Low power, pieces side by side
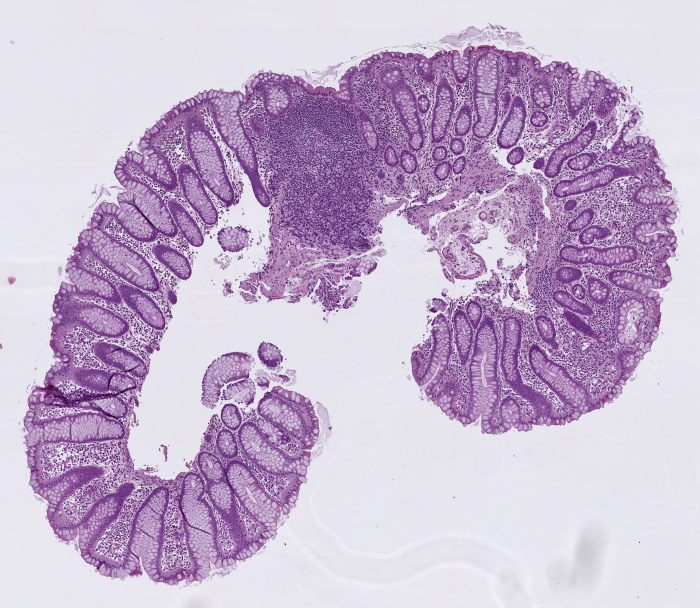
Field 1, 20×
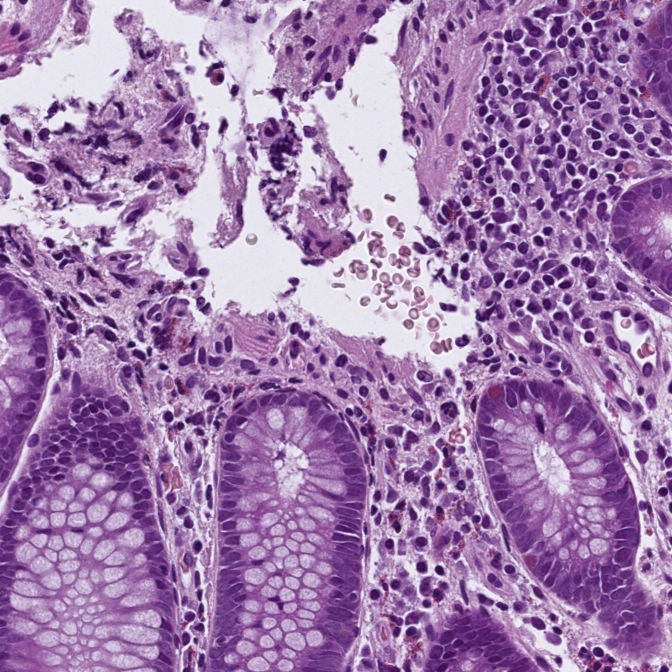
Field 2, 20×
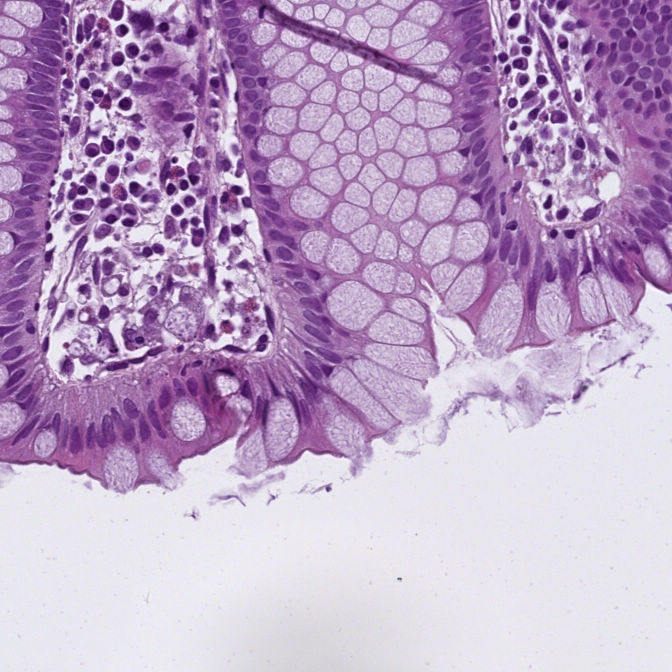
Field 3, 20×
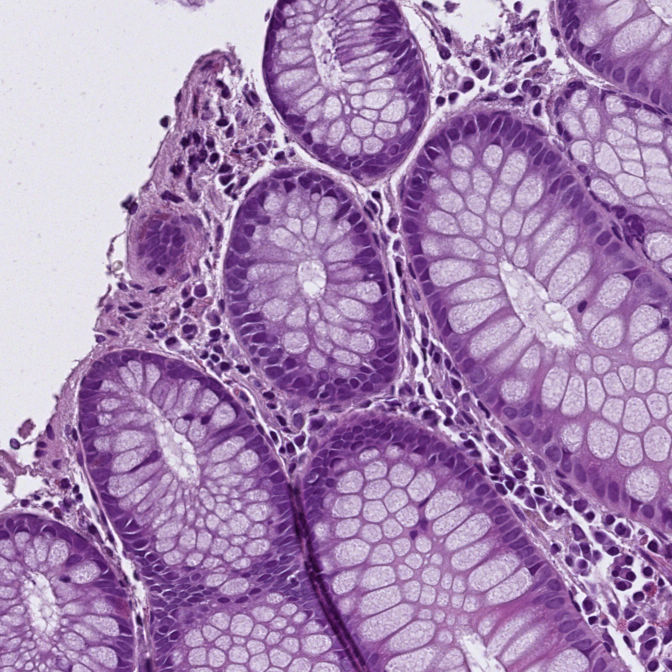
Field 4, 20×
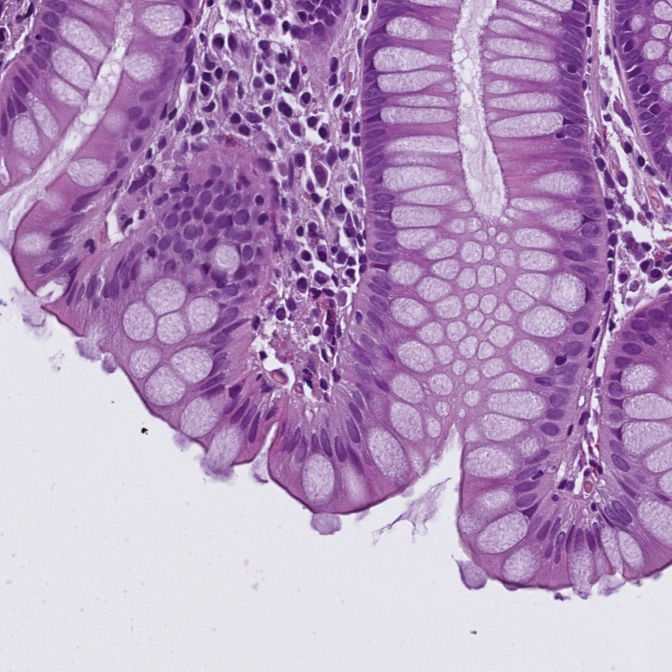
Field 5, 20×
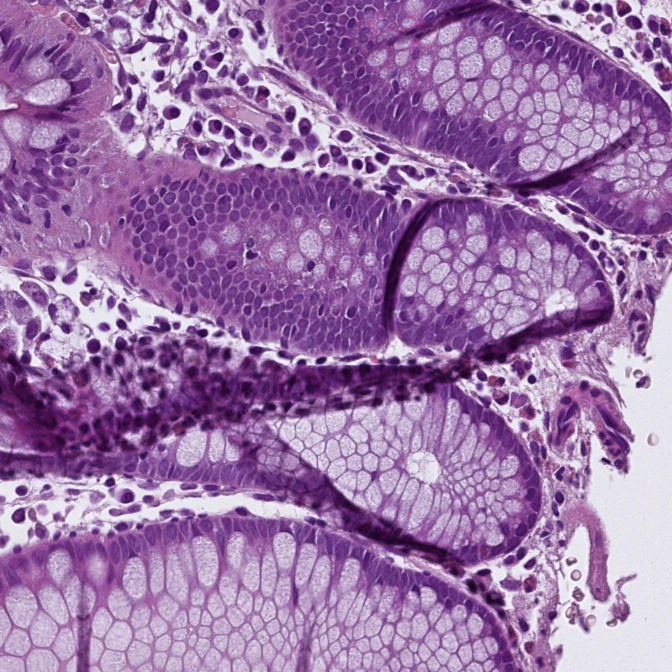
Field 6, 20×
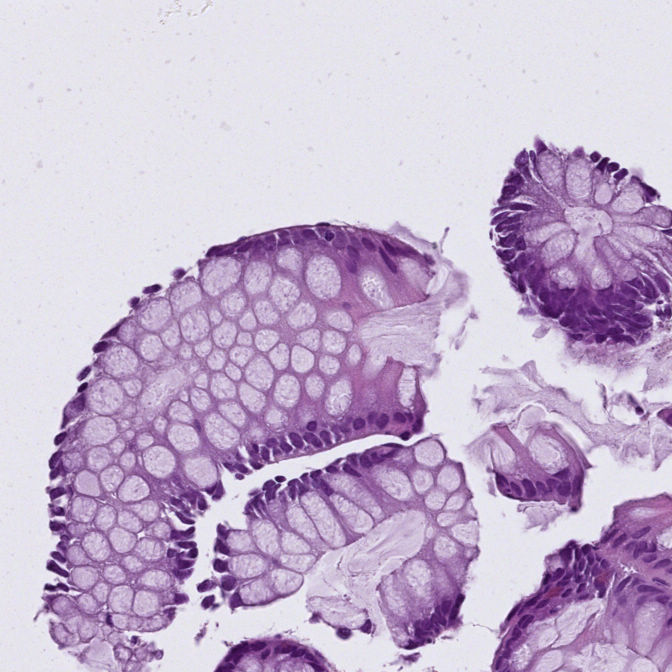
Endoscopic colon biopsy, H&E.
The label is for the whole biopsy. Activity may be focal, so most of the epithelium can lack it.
Inactive: the epithelium is free of neutrophils.